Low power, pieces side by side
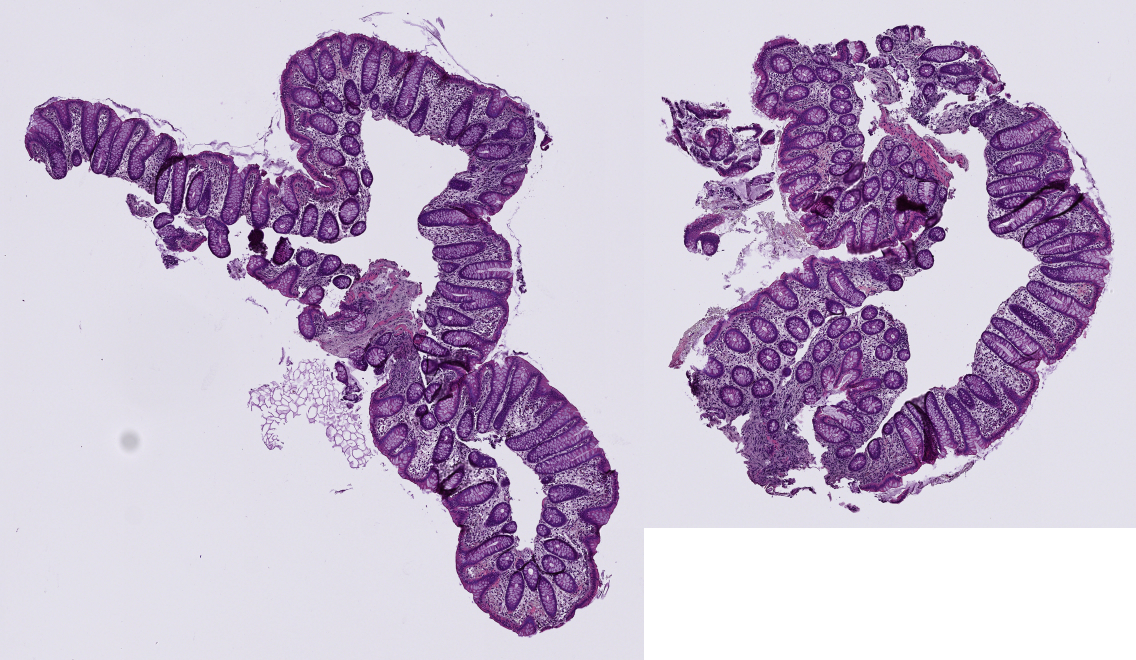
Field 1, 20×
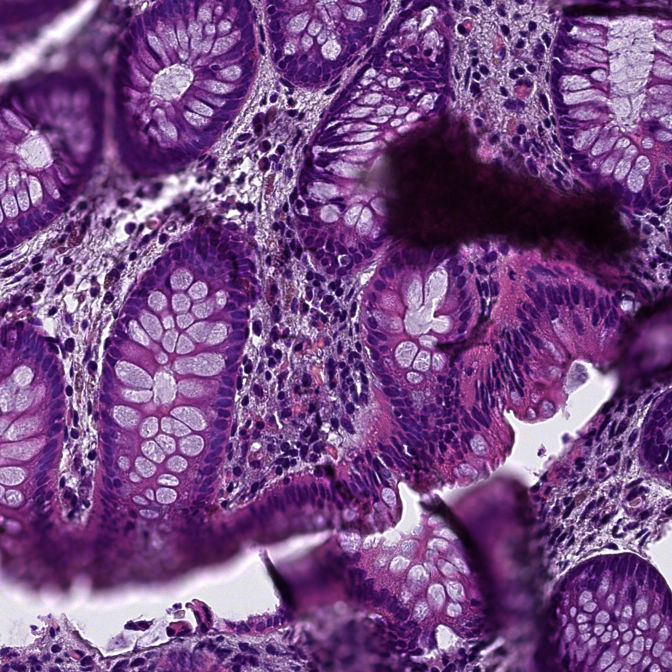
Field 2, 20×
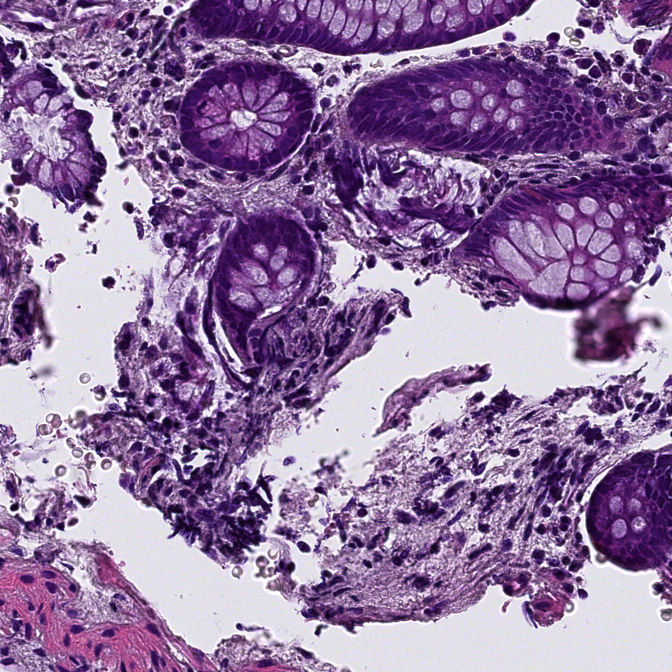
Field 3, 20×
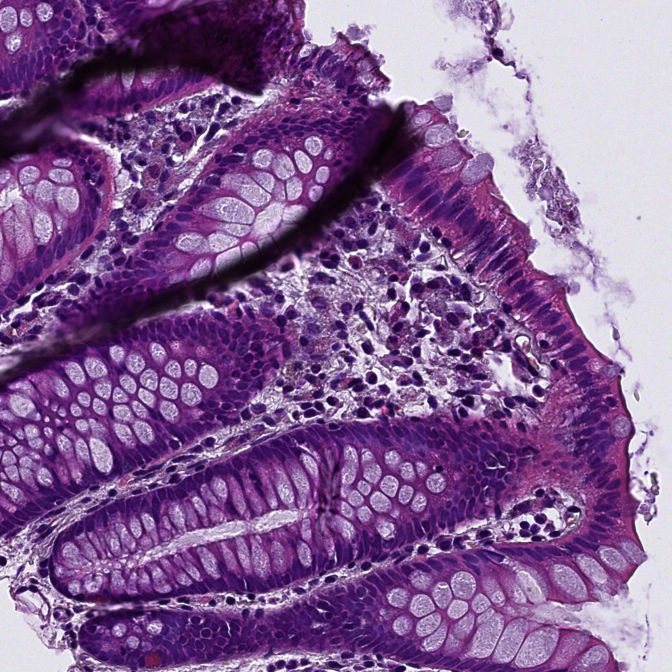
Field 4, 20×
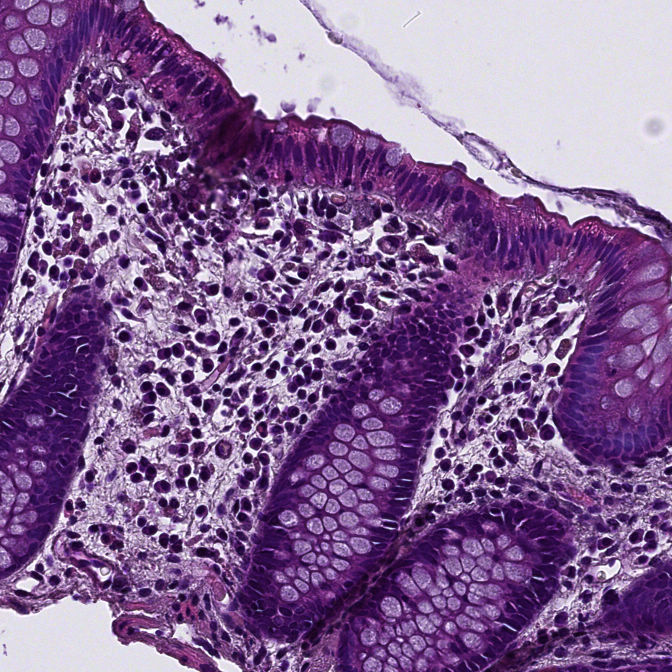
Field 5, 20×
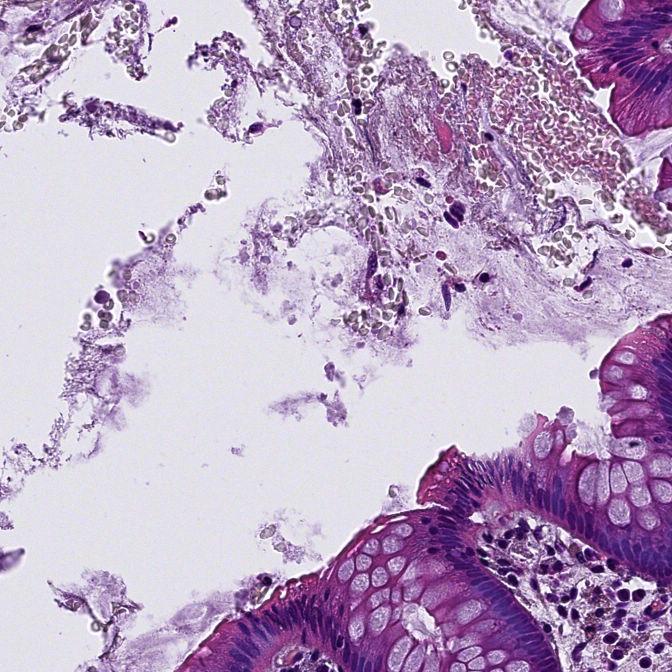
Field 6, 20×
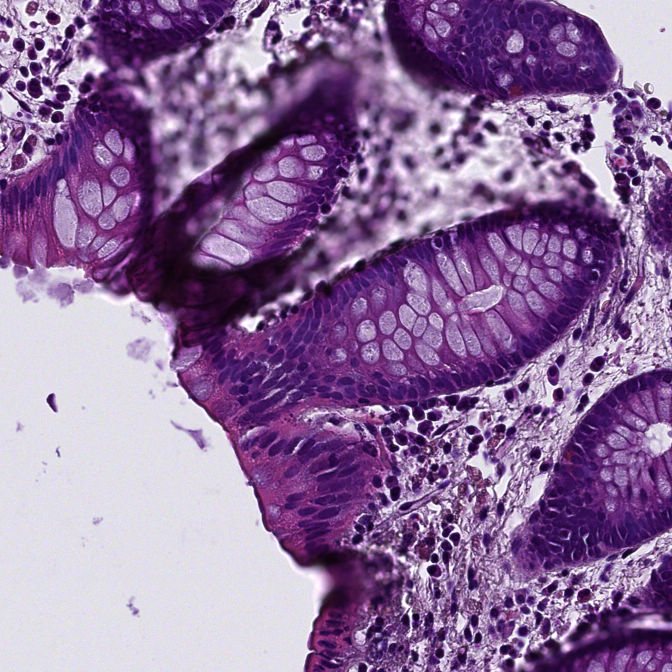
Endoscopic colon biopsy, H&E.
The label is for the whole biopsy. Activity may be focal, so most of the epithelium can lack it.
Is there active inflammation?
Colonic mucosa without active inflammation.